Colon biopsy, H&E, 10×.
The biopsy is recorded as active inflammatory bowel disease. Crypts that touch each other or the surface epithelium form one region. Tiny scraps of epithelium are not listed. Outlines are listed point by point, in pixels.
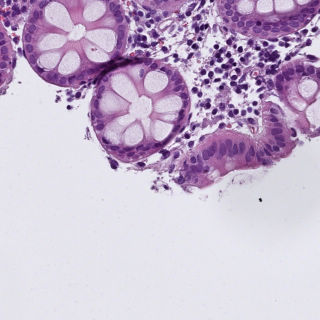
Epithelium:
0,25 0,87 7,80 13,62 12,46
41,0 23,31 26,59 59,87 95,79 90,120 102,146 134,162 171,142 189,115 188,86 159,59 125,55 129,25 119,2; excluding 116,77 125,78 132,85 138,97 146,97 151,101 151,111 147,116 149,120 148,127 144,125 140,118 136,118 126,125 119,123 120,118 130,114 132,103 115,89; excluding 47,10 51,7 52,4 56,4 63,8 68,15 69,22 73,26 81,25 84,27 85,29 84,35 76,40 69,38 70,32 65,28 63,24 61,23 55,24 48,20
319,67 302,60 286,65 265,95 261,129 253,135 225,131 211,136 182,160 178,185 186,190 203,189 233,171 267,168 286,159 296,146 297,131 307,132 311,126 309,110 319,98
216,1 217,12 229,29 260,39 286,35 303,27 319,7 319,0
Epithelium makes up about 55% of the tissue, in 4 regions, 4 cut by the border.